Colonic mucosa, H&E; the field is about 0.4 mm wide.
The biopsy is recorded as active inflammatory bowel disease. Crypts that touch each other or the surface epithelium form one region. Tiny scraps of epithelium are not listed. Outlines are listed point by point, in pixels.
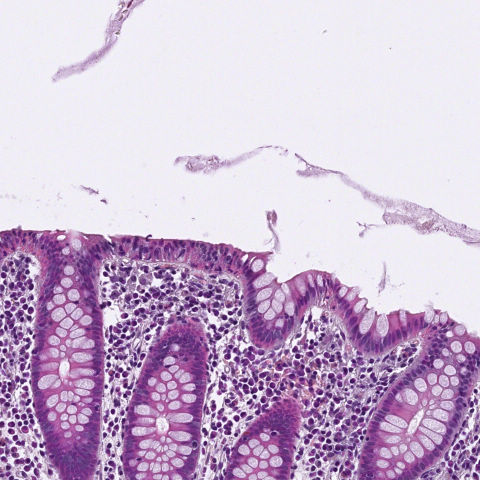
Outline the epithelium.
(0, 232) (0, 282) (1, 264) (14, 253) (29, 253) (40, 265) (31, 388) (46, 452) (60, 479) (92, 479) (99, 461) (105, 342) (98, 279) (110, 260) (233, 275) (244, 291) (249, 334) (267, 348) (283, 343) (313, 307) (332, 312) (353, 345) (371, 356) (420, 340) (416, 361) (369, 424) (358, 479) (416, 479) (433, 466) (479, 382) (479, 337) (438, 309) (380, 315) (353, 287) (323, 270) (280, 282) (266, 268) (266, 253) (227, 243) (21, 227)
(195, 325) (170, 328) (150, 349) (124, 426) (127, 479) (194, 479) (209, 378) (207, 342)
(295, 403) (287, 400) (276, 404) (248, 428) (232, 449) (224, 479) (291, 479) (301, 423)
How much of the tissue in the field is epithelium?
About 50%.